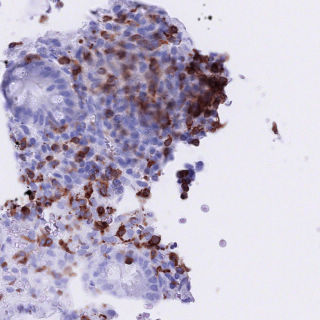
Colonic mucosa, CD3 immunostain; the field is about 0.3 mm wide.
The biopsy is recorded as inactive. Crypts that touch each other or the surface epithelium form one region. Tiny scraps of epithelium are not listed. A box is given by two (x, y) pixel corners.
Epithelium:
(0, 55)-(79, 132)
(93, 250)-(166, 309)
Epithelium makes up about 15% of the tissue, in 2 regions, 1 cut by the border.